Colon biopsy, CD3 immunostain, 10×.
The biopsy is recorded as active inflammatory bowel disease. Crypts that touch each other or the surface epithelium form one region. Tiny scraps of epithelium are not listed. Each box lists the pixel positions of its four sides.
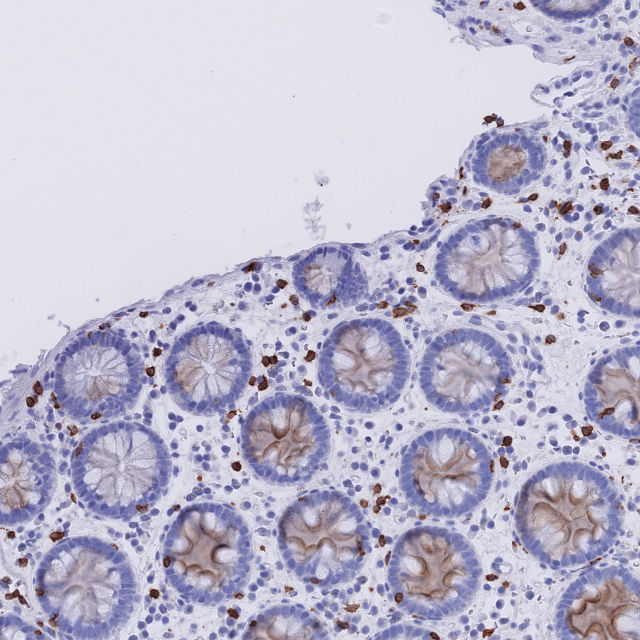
Epithelium:
left=528, top=0, right=613, bottom=22
left=627, top=88, right=639, bottom=137
left=293, top=245, right=368, bottom=309
left=435, top=217, right=541, bottom=303
left=473, top=130, right=546, bottom=196
left=586, top=227, right=639, bottom=319
left=54, top=330, right=144, bottom=422
left=164, top=322, right=254, bottom=417
left=318, top=318, right=410, bottom=414
left=419, top=328, right=514, bottom=415
left=583, top=345, right=639, bottom=439
left=0, top=439, right=56, bottom=526
left=72, top=422, right=171, bottom=520
left=162, top=503, right=255, bottom=606
left=241, top=394, right=331, bottom=486
left=277, top=491, right=371, bottom=587
left=399, top=427, right=495, bottom=518
left=514, top=461, right=625, bottom=568
left=0, top=615, right=49, bottom=639
left=36, top=536, right=141, bottom=639
left=242, top=605, right=332, bottom=639
left=374, top=624, right=441, bottom=639
left=387, top=526, right=482, bottom=621
left=554, top=566, right=639, bottom=639
Epithelium makes up about 45% of the tissue, in 24 regions, 10 cut by the border.